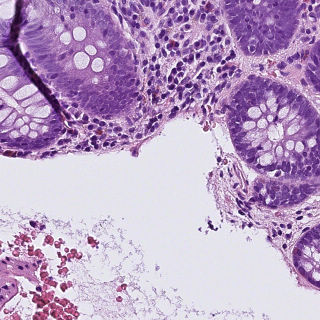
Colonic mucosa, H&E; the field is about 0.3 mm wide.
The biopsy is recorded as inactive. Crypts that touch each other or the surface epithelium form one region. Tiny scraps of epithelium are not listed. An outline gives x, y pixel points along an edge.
Epithelium makes up about 45% of the tissue, in 5 regions, 5 cut by the border.
Epithelium:
(0, 0) (0, 144) (38, 151) (65, 123) (28, 56) (87, 112) (112, 119) (131, 111) (141, 84) (133, 47) (100, 0)
(220, 0) (236, 44) (249, 57) (265, 58) (288, 46) (298, 28) (300, 0)
(319, 41) (305, 65) (318, 110) (291, 86) (261, 76) (238, 85) (224, 108) (234, 148) (257, 174) (252, 196) (266, 208) (292, 208) (319, 191)
(318, 223) (297, 242) (293, 249) (292, 259) (297, 273) (319, 290) (319, 261) (314, 258) (315, 253) (319, 254)
(39, 259) (36, 257) (28, 261) (11, 257) (0, 259) (0, 310) (4, 304) (17, 293) (20, 283) (19, 277) (23, 277) (32, 283) (39, 282) (37, 271) (41, 264)